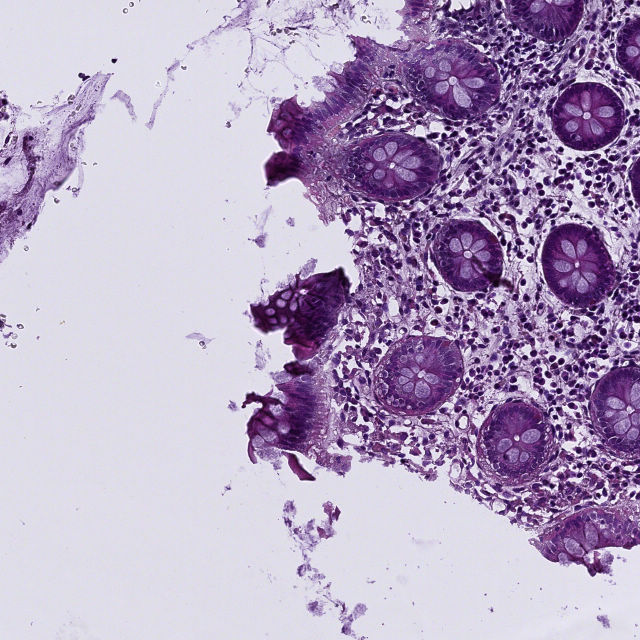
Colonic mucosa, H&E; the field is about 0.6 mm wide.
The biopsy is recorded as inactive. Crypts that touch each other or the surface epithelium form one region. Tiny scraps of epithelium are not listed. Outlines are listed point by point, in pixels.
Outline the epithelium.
355,37 351,41 353,59 329,73 322,99 309,105 290,99 272,116 269,127 282,151 266,171 275,183 299,180 312,195 340,177 380,200 413,198 431,188 438,173 438,155 423,140 399,133 368,137 350,146 331,145 327,140 368,98 377,72 391,55 385,45
405,24 421,30 428,24 438,0 403,0 404,7 401,13
419,49 405,64 404,75 411,91 428,107 460,121 484,113 498,100 499,75 468,43 447,39
505,0 515,23 549,43 570,36 584,13 585,0
577,83 558,99 552,114 552,126 568,147 578,151 602,148 616,138 625,121 623,104 610,88 602,84
639,18 630,22 621,31 617,45 617,60 625,71 638,80
448,224 432,249 432,259 444,279 465,292 477,292 498,282 504,255 495,236 473,220
568,223 556,228 547,238 541,256 543,272 549,288 560,300 575,307 590,306 611,292 616,269 610,253 592,230
338,271 298,279 253,310 263,331 284,332 293,360 279,376 277,390 260,399 260,407 246,424 247,455 253,464 268,460 277,465 285,457 304,481 313,477 301,465 298,454 341,477 352,464 351,456 329,452 332,412 321,375 320,351 337,324 350,287
443,337 406,338 385,358 383,390 392,410 410,416 422,415 436,409 455,393 465,370 464,360 458,349
624,367 601,380 592,402 604,442 617,453 639,454 639,370
511,402 496,409 485,420 479,432 479,441 482,450 500,475 509,481 522,483 530,479 545,460 549,449 550,424 539,411 526,403
639,521 620,512 588,508 558,524 543,542 543,552 553,561 572,562 602,548 627,550 639,546
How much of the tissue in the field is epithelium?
About 35%.